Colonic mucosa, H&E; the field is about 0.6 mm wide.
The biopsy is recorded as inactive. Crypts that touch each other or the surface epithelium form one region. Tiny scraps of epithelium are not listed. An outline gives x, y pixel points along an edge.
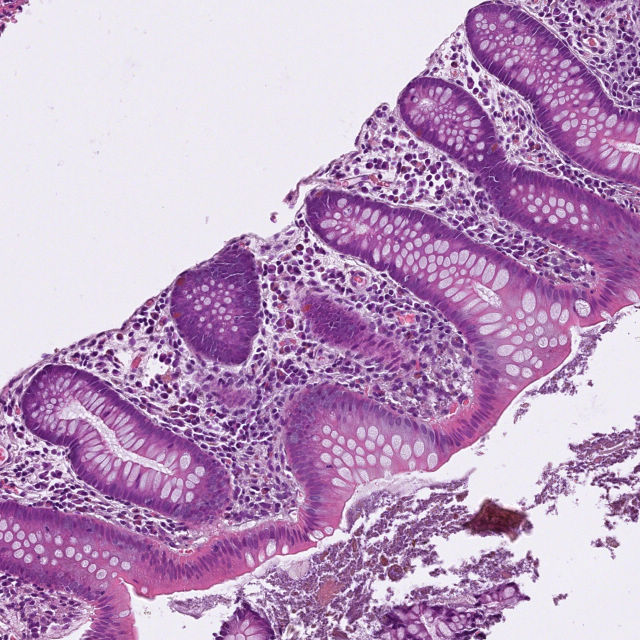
Epithelium makes up about 50% of the tissue, in 7 regions, 4 cut by the border.
Epithelium:
639,217 510,161 495,125 466,90 439,77 417,77 397,102 407,127 471,172 502,217 587,258 596,284 556,285 420,209 321,190 306,203 317,237 387,273 465,337 474,357 471,403 447,420 424,422 338,385 314,385 289,405 284,425 287,460 303,492 295,515 222,530 179,553 90,516 0,500 0,571 83,600 92,611 84,639 137,639 128,585 148,600 202,591 277,555 316,547 338,529 361,486 385,475 436,471 565,360 572,327 599,325 639,302
472,9 465,33 473,55 532,107 552,144 590,172 639,187 639,111 618,107 569,47 517,6
232,243 179,277 170,312 190,349 215,363 236,366 253,350 262,322 262,299 253,256
33,378 20,401 22,419 34,435 66,451 80,479 200,529 219,522 232,487 218,461 90,372 49,365; excluding 65,409 70,408 74,403 78,403 93,416 95,416 99,420 102,421 108,429 114,433 117,444 120,447 140,457 151,461 155,461 168,469 169,472 165,473 149,466 145,466 139,462 132,460 124,460 120,458 111,449 110,445 106,441 104,436 86,418 81,417 62,418 61,415
303,299 304,316 320,339 332,346 354,349 390,363 399,359 401,353 396,344 378,334 366,318 325,295 312,293
275,634 267,617 245,606 237,609 222,624 215,639 273,639
530,598 508,582 448,605 398,605 381,617 380,631 390,639 486,639 490,627 505,619 504,609